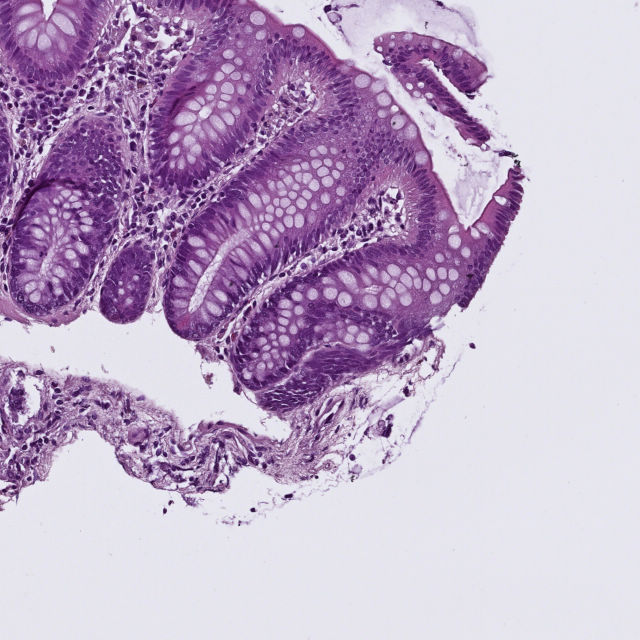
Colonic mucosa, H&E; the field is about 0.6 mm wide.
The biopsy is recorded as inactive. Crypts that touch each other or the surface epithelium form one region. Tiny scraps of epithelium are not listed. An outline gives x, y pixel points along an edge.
Epithelium makes up about 60% of the tissue, in 5 regions, 2 cut by the border.
Epithelium:
1,109 0,109 0,211 9,183 9,175 11,171 11,150 13,145 8,131 8,123 4,113
0,0 5,60 41,86 73,78 123,2 193,24 195,41 148,124 151,178 167,193 219,174 288,81 315,89 317,109 283,130 183,235 163,298 168,324 183,339 212,336 265,278 334,235 374,190 396,184 403,192 402,232 284,282 240,333 229,360 267,412 308,407 394,363 411,340 431,334 434,318 466,308 520,210 521,165 465,225 389,82 338,57 309,28 254,0 56,0 48,15 43,0
104,118 79,119 65,129 16,207 8,284 17,306 34,318 62,309 83,291 114,229 123,138
377,38 374,48 381,55 383,65 408,96 415,101 423,100 434,111 447,117 465,140 482,148 491,137 489,131 428,64 433,63 460,92 470,98 484,84 484,64 461,46 438,37 402,31 386,32
137,245 118,255 101,290 100,310 107,319 118,324 135,321 145,310 151,292 155,258